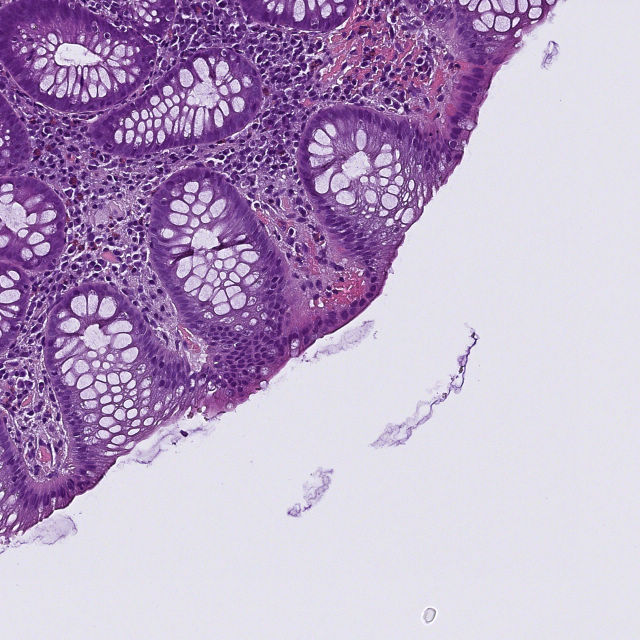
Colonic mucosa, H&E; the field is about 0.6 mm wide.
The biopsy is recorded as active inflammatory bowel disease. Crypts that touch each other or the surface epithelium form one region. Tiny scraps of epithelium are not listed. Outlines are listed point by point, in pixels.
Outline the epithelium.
0,93 1,354 18,336 27,310 30,279 26,272 47,271 57,265 67,240 68,217 60,198 39,180 6,176 28,158 31,146 25,128
560,0 404,0 451,43 459,70 439,118 338,105 310,121 299,173 349,272 345,290 321,305 303,295 261,219 223,176 192,167 160,187 150,258 204,359 169,348 114,288 71,290 53,309 44,343 68,435 64,471 37,481 0,408 0,538 68,507 169,422 236,408 365,311 406,232 460,164 493,77
0,60 32,98 67,113 101,110 143,84 176,3 94,0 110,9 111,23 65,0 21,0 0,13; excluding 55,55 58,48 63,44 79,45 97,56 99,60 84,65 75,63 65,65 59,64 56,61
261,81 252,64 232,49 198,51 143,95 102,117 91,134 103,149 135,159 215,142 255,118 263,100
239,0 246,14 256,21 319,33 340,26 353,14 357,0
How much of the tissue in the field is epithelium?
About 60%.